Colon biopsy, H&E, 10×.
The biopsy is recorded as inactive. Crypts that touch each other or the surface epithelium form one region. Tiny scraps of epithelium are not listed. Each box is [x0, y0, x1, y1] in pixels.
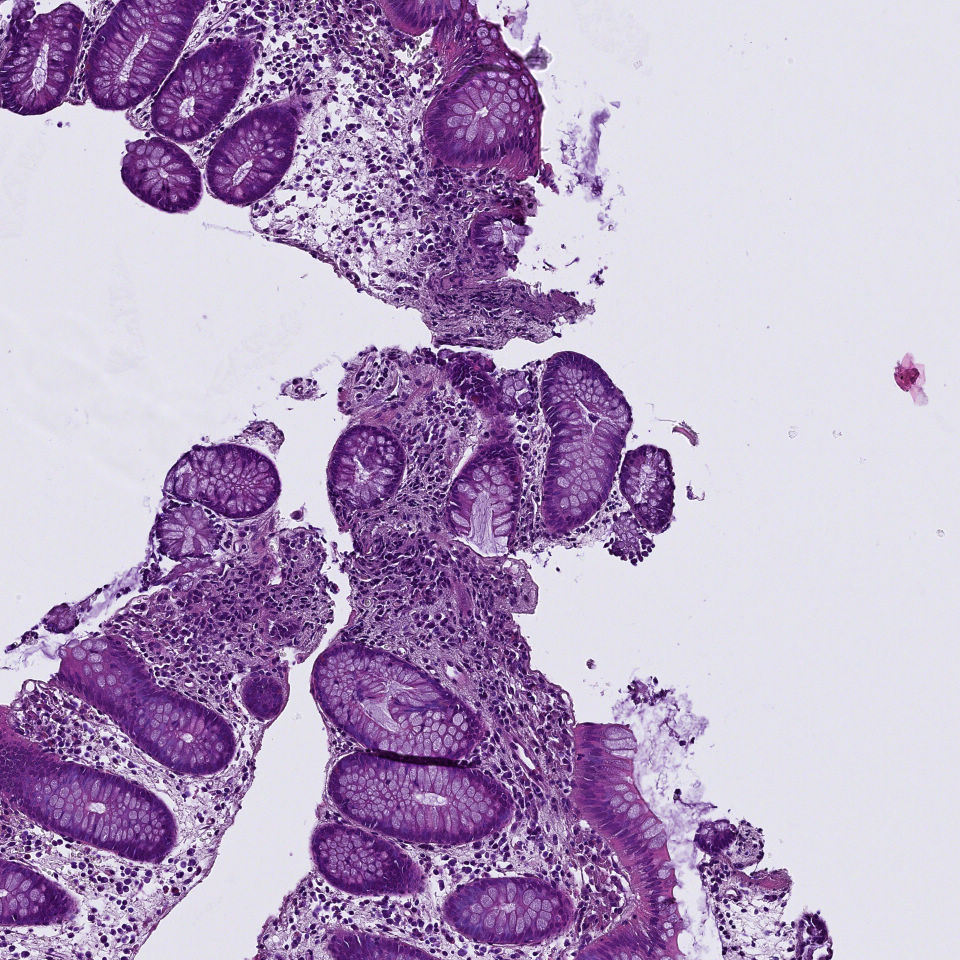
Epithelium:
[0, 0, 83, 117]
[85, 0, 255, 145]
[206, 95, 312, 207]
[378, 0, 559, 194]
[121, 138, 202, 214]
[470, 207, 529, 271]
[424, 348, 523, 554]
[541, 351, 676, 566]
[153, 443, 282, 588]
[327, 423, 407, 512]
[42, 596, 92, 633]
[50, 635, 237, 777]
[0, 705, 178, 864]
[242, 674, 287, 721]
[311, 642, 514, 846]
[569, 722, 685, 959]
[0, 858, 77, 928]
[311, 823, 426, 896]
[444, 876, 574, 946]
[692, 819, 737, 855]
[328, 928, 440, 959]
Epithelium makes up about 40% of the tissue, in 21 regions, 7 cut by the border.